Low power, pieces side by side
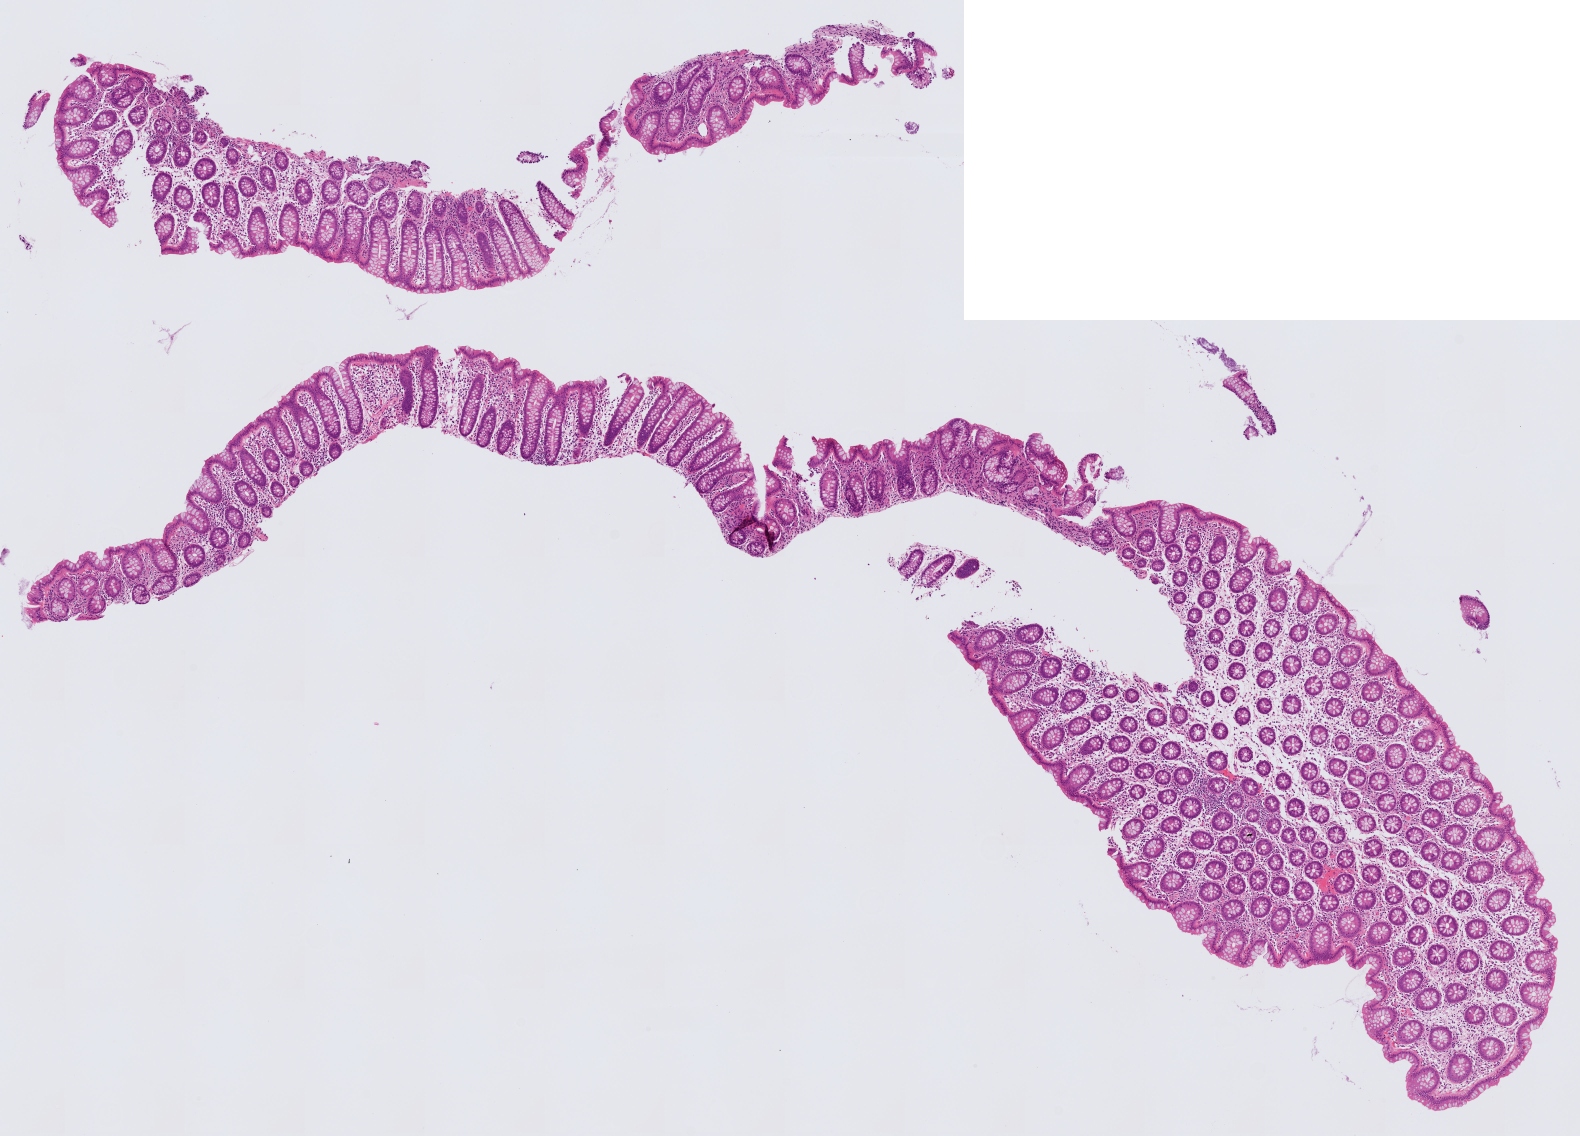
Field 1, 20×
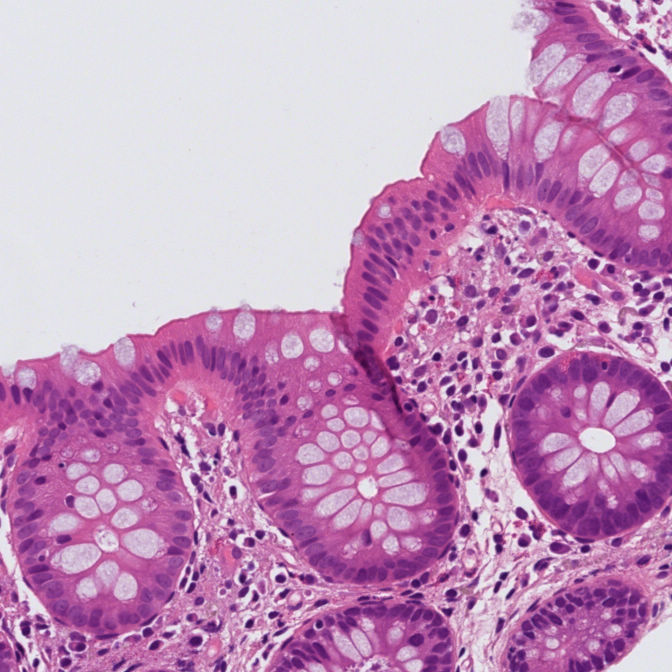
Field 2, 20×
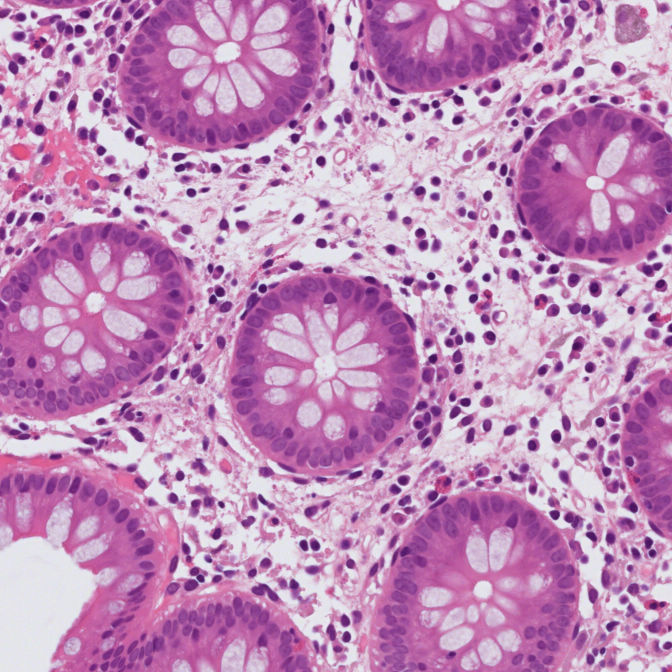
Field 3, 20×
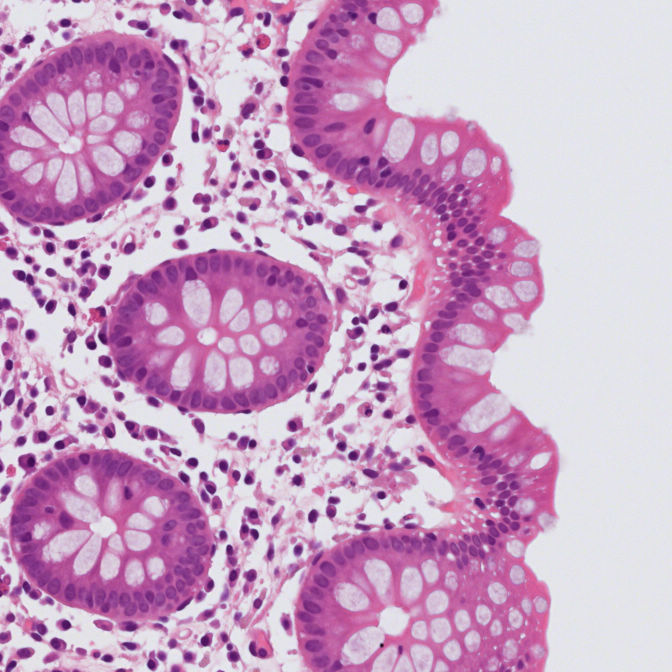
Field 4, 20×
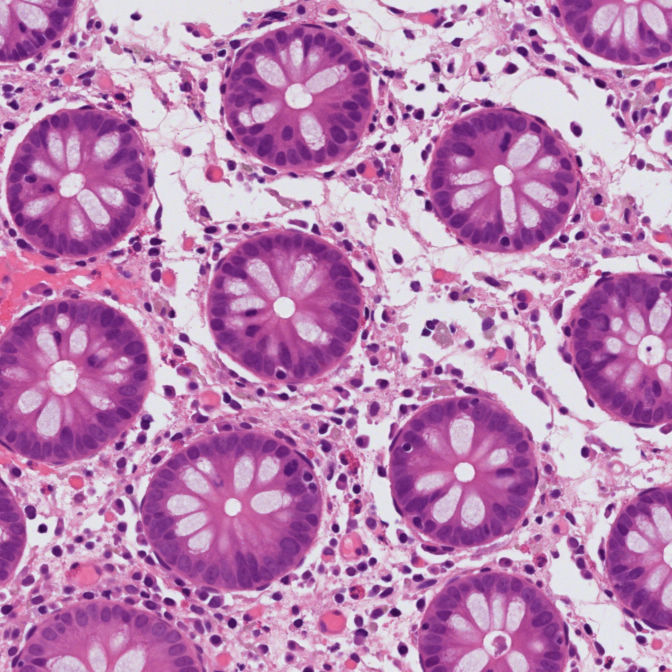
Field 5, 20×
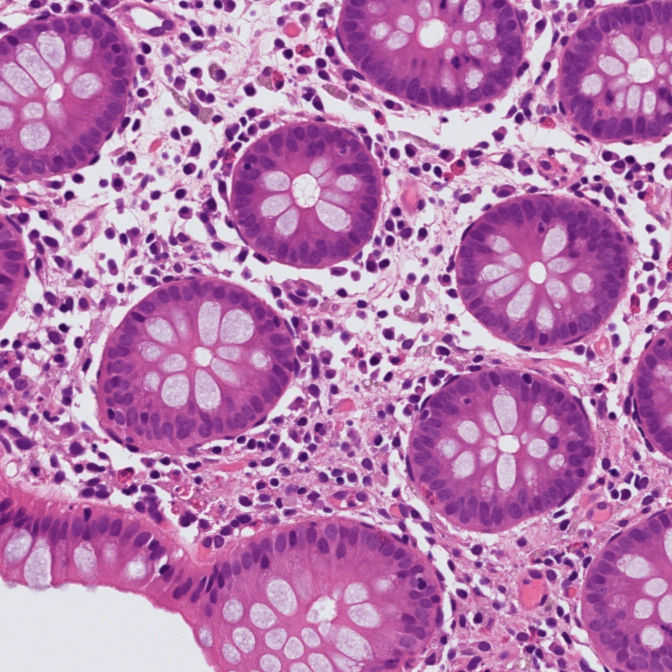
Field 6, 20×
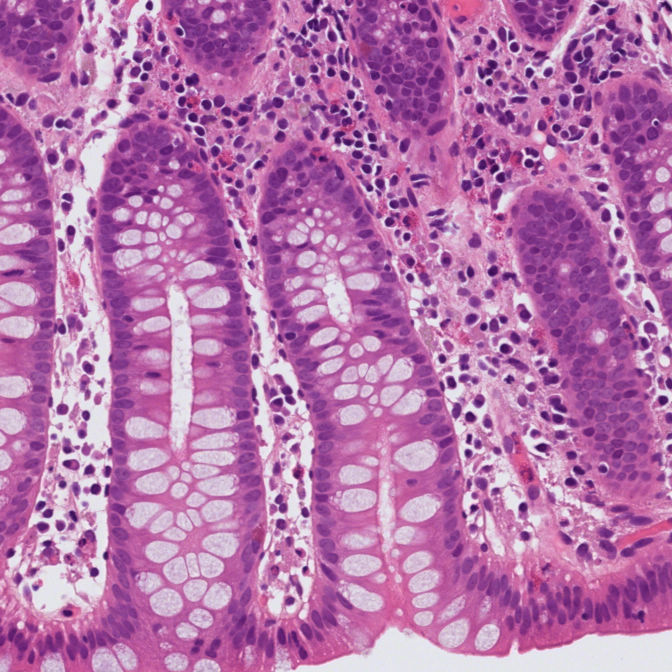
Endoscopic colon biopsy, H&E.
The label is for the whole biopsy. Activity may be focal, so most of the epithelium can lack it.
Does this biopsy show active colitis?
Colonic mucosa without active inflammation.